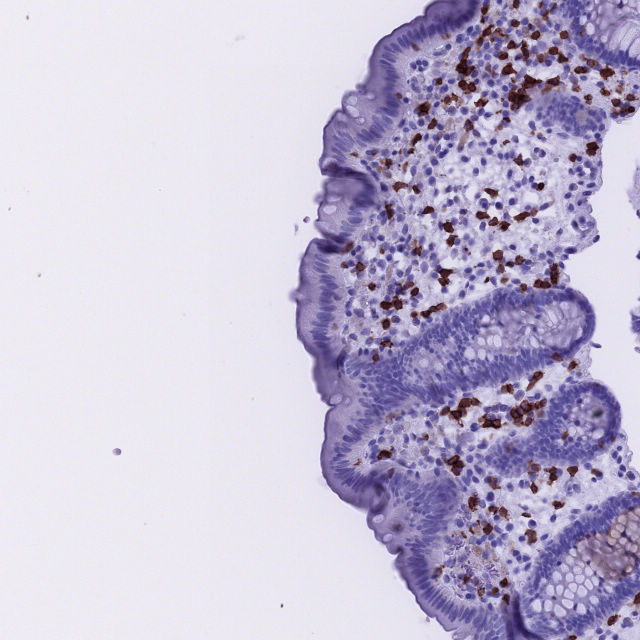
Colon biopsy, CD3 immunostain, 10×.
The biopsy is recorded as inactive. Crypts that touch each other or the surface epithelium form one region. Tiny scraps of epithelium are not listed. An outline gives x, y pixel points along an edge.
Epithelium:
436,0 378,42 365,79 344,95 324,129 319,235 300,260 294,294 297,333 328,406 321,467 333,491 367,514 423,611 452,639 580,635 608,621 639,591 639,493 618,494 567,526 540,554 510,605 496,609 466,602 442,579 443,543 464,499 454,476 439,468 371,468 361,458 368,439 404,406 441,404 570,359 595,329 594,310 580,293 511,286 454,308 387,354 353,349 340,333 341,264 377,198 355,159 396,129 409,63 462,29 481,3
537,108 537,115 542,121 557,125 576,136 601,133 606,128 602,111 587,106 572,95 547,93 543,95
563,0 574,41 583,52 613,68 639,70 639,0
621,408 613,394 597,382 584,381 563,389 529,435 500,440 488,451 485,462 504,477 519,477 542,465 576,466 594,460 618,436
Epithelium makes up about 45% of the tissue, in 4 regions, 2 cut by the border.